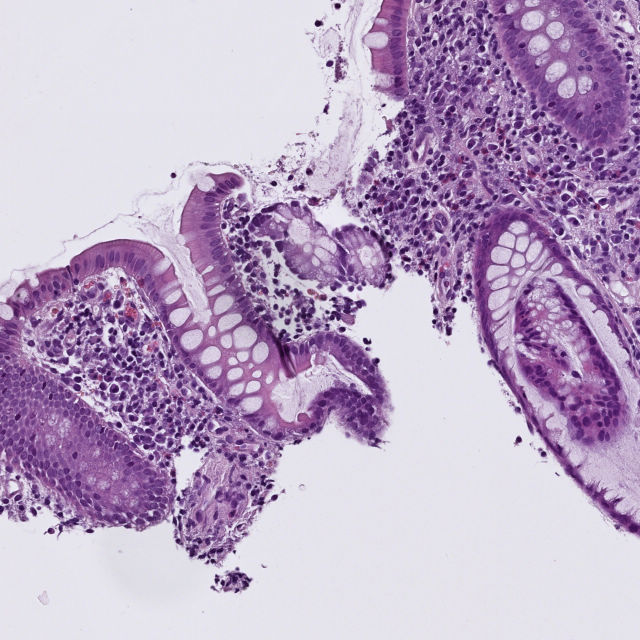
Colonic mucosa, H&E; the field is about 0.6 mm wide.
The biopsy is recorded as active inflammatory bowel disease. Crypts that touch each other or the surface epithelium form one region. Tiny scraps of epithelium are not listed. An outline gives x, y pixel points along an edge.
Epithelium:
383,0 365,40 378,80 376,90 400,102 408,93 406,30 412,0
490,0 506,57 542,107 591,147 619,138 628,123 628,81 583,1
233,172 209,173 210,185 194,187 181,215 180,232 207,301 206,321 197,318 168,256 132,239 90,247 67,265 26,279 0,302 0,459 81,513 154,525 176,496 163,473 24,351 23,332 35,314 109,271 137,283 181,360 236,420 262,436 295,442 330,420 371,442 384,430 386,386 357,343 336,332 286,343 254,305 221,231 222,203 243,182; excluding 363,385 361,388 355,382 338,381 321,391 293,420 287,420 284,417 282,406 276,400 276,389 281,384 308,370 330,363 336,363
249,226 274,242 288,269 303,281 335,290 344,284 381,288 393,280 393,250 368,227 351,224 330,231 297,201 263,209
501,211 481,230 473,261 486,346 565,472 639,536 639,507 624,508 624,496 585,476 591,455 626,437 639,441 639,373 614,306 545,227 520,210
Epithelium makes up about 45% of the tissue, in 5 regions, 4 cut by the border.